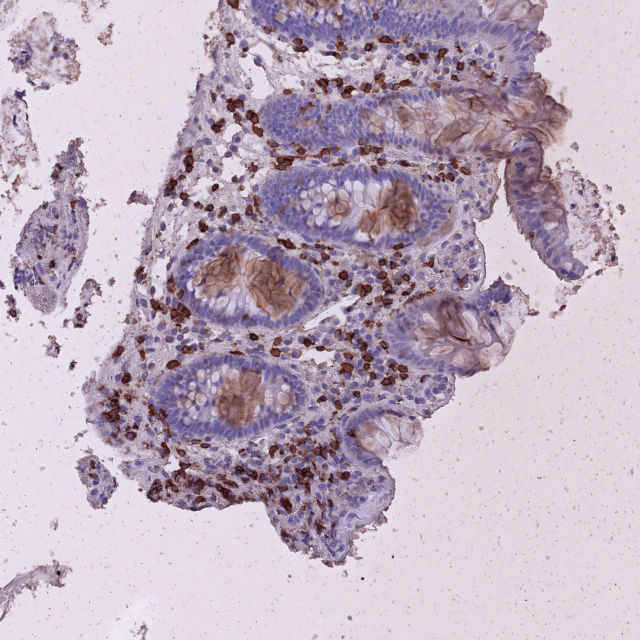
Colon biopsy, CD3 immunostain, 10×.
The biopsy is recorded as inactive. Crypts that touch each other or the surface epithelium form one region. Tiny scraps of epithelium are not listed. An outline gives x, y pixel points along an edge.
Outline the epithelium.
(247, 0) (250, 12) (272, 33) (289, 37) (487, 43) (502, 63) (504, 83) (497, 89) (435, 83) (351, 101) (288, 91) (261, 107) (262, 127) (302, 153) (370, 144) (434, 157) (504, 158) (506, 200) (518, 230) (549, 269) (568, 282) (583, 279) (583, 246) (571, 236) (566, 198) (547, 161) (568, 112) (535, 67) (548, 42) (537, 5) (529, 0)
(171, 280) (170, 289) (196, 316) (234, 330) (278, 333) (300, 327) (324, 294) (308, 264) (236, 230) (198, 241)
(257, 186) (266, 214) (287, 230) (357, 251) (431, 246) (457, 218) (446, 191) (397, 169) (293, 167)
(152, 409) (183, 437) (234, 443) (296, 418) (309, 391) (295, 372) (260, 355) (212, 353) (169, 372) (157, 385)
(514, 295) (497, 282) (468, 296) (412, 300) (386, 323) (390, 348) (411, 367) (445, 379) (476, 375) (507, 349) (503, 334) (511, 331)
(406, 410) (386, 406) (367, 408) (349, 421) (344, 443) (357, 465) (381, 471) (394, 447) (407, 447) (420, 433) (420, 425)
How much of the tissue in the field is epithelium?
About 35%.